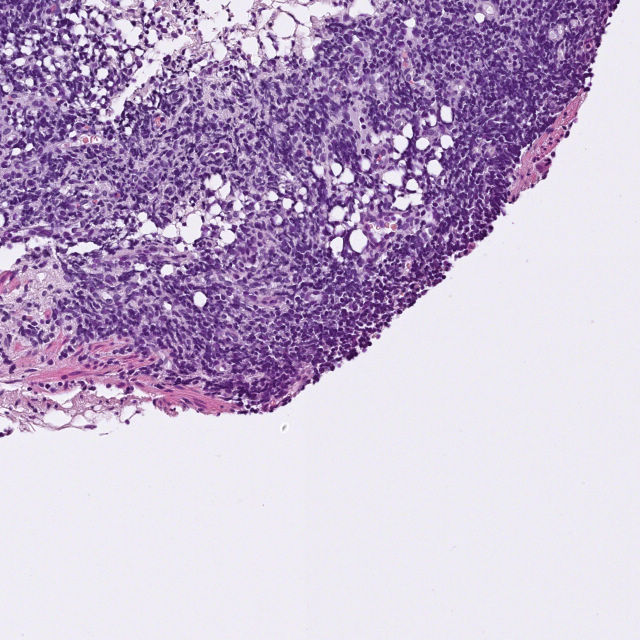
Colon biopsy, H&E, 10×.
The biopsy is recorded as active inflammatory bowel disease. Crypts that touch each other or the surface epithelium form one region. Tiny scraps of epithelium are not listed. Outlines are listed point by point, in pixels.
There is no epithelium in this field.